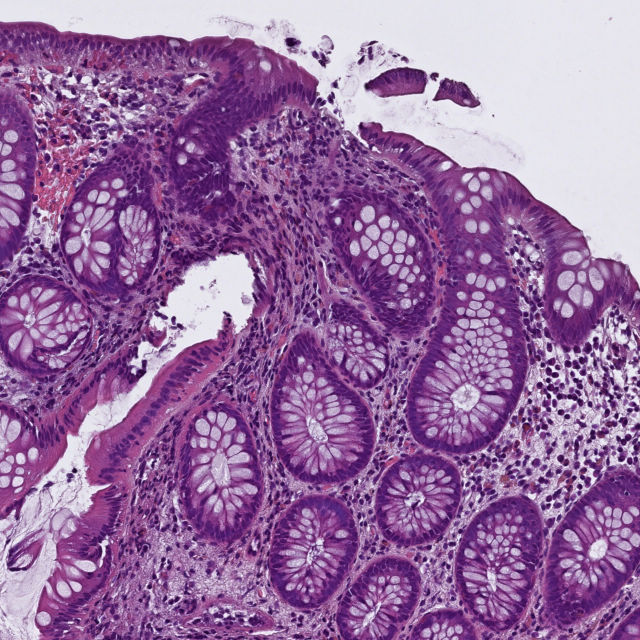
Colon biopsy, H&E, 10×.
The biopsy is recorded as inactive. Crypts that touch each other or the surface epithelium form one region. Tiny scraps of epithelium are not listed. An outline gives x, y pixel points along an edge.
Epithelium:
(12, 90) (0, 91) (0, 264) (20, 250) (36, 195) (37, 137)
(0, 21) (0, 63) (97, 75) (116, 71) (147, 76) (211, 72) (214, 84) (175, 128) (165, 158) (169, 183) (179, 202) (210, 225) (231, 215) (237, 206) (233, 142) (251, 125) (286, 108) (313, 112) (324, 104) (315, 77) (247, 39) (117, 38) (60, 31) (40, 22)
(363, 122) (359, 132) (369, 147) (423, 188) (437, 211) (446, 253) (438, 325) (408, 390) (411, 432) (423, 446) (449, 455) (479, 451) (506, 426) (528, 377) (520, 292) (507, 257) (511, 228) (525, 229) (541, 251) (545, 316) (561, 344) (585, 340) (609, 307) (621, 310) (639, 334) (639, 284) (626, 265) (596, 257) (578, 228) (505, 171) (465, 167) (408, 134)
(430, 80) (419, 69) (399, 67) (391, 69) (372, 80) (368, 84) (368, 89) (385, 100) (422, 94) (425, 92)
(434, 95) (438, 101) (449, 100) (464, 108) (472, 108) (478, 104) (478, 100) (467, 85) (454, 80) (442, 80)
(134, 140) (119, 146) (71, 193) (61, 216) (60, 256) (75, 280) (97, 297) (121, 299) (142, 290) (161, 253) (163, 224) (155, 202) (153, 164)
(348, 189) (325, 216) (336, 254) (379, 321) (399, 338) (410, 339) (429, 324) (436, 305) (437, 271) (429, 242) (417, 222) (387, 194) (372, 186)
(163, 330) (146, 327) (108, 359) (52, 415) (30, 418) (18, 408) (0, 401) (1, 519) (15, 509) (14, 516) (18, 520) (21, 506) (64, 455) (68, 437) (79, 434) (91, 411) (119, 396) (128, 395) (137, 386) (148, 368) (147, 363) (139, 359) (139, 347) (142, 343) (149, 343) (160, 348) (167, 336)
(27, 275) (0, 298) (0, 353) (7, 365) (31, 378) (55, 378) (92, 348) (96, 317) (60, 281)
(228, 316) (214, 338) (186, 348) (165, 365) (126, 416) (92, 439) (84, 464) (90, 485) (97, 489) (88, 509) (78, 514) (60, 509) (45, 527) (9, 550) (7, 567) (26, 570) (48, 537) (55, 543) (55, 567) (34, 616) (38, 639) (93, 639) (87, 612) (113, 574) (114, 543) (129, 504) (137, 458) (169, 413) (226, 360) (237, 341)
(342, 298) (325, 304) (321, 324) (294, 339) (270, 398) (277, 455) (294, 477) (319, 486) (359, 475) (377, 436) (368, 405) (339, 376) (369, 389) (392, 363) (388, 340)
(212, 400) (201, 403) (185, 419) (178, 445) (178, 495) (198, 533) (228, 545) (252, 527) (264, 503) (266, 484) (245, 418) (230, 403)
(325, 495) (310, 495) (293, 504) (280, 518) (268, 554) (269, 576) (278, 595) (301, 611) (317, 609) (333, 598) (360, 544) (348, 508)
(442, 457) (415, 454) (398, 459) (380, 483) (375, 519) (395, 545) (405, 548) (432, 542) (446, 532) (457, 514) (463, 494) (461, 477)
(523, 496) (504, 497) (480, 512) (457, 551) (457, 590) (474, 618) (494, 632) (512, 628) (526, 612) (544, 544) (542, 516)
(627, 469) (588, 492) (553, 535) (543, 618) (552, 627) (578, 624) (602, 609) (639, 566) (639, 477)
(410, 562) (387, 556) (373, 562) (356, 579) (340, 601) (336, 624) (344, 639) (394, 639) (410, 619) (422, 592) (421, 577)
(409, 638) (479, 639) (473, 624) (456, 609) (440, 609) (427, 614) (412, 630)
(639, 608) (618, 626) (610, 639) (639, 639)
Epithelium makes up about 55% of the tissue, in 19 regions, 10 cut by the border.